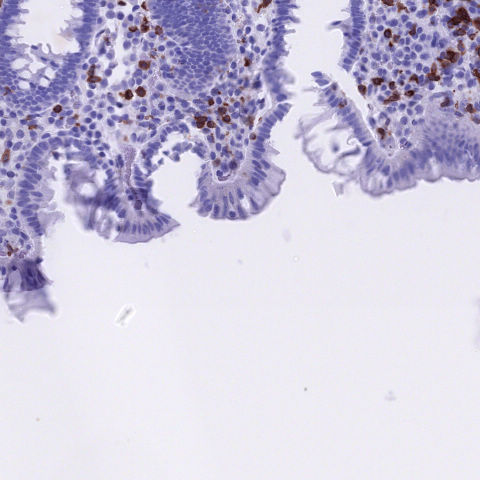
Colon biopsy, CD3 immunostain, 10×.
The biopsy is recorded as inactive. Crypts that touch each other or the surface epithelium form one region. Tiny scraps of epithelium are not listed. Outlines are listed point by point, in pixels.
Epithelium makes up about 50% of the tissue, in 5 regions, 5 cut by the border.
Epithelium:
(301, 0) (275, 2) (270, 48) (262, 71) (271, 106) (251, 137) (246, 163) (236, 178) (219, 183) (213, 174) (211, 154) (206, 144) (185, 124) (164, 123) (137, 155) (130, 183) (143, 207) (132, 209) (115, 172) (81, 141) (61, 136) (41, 141) (28, 152) (22, 163) (14, 196) (18, 215) (34, 250) (21, 260) (6, 260) (0, 256) (0, 293) (23, 295) (46, 290) (52, 284) (42, 267) (44, 252) (41, 239) (47, 237) (53, 226) (64, 217) (56, 209) (54, 190) (50, 187) (50, 183) (56, 180) (57, 170) (49, 164) (51, 158) (65, 160) (61, 171) (66, 202) (74, 207) (84, 229) (94, 231) (104, 239) (109, 239) (115, 231) (113, 240) (144, 243) (161, 238) (177, 227) (178, 222) (160, 209) (161, 202) (152, 193) (154, 181) (151, 175) (165, 157) (179, 162) (181, 155) (188, 151) (201, 161) (196, 176) (197, 194) (192, 203) (200, 216) (244, 221) (261, 213) (279, 194) (286, 178) (285, 171) (271, 160) (279, 151) (270, 138) (273, 127) (283, 120) (292, 106) (288, 100) (295, 95) (285, 88) (287, 84) (294, 84) (295, 78) (284, 68) (283, 59) (288, 55) (285, 36) (294, 31) (286, 26) (300, 23) (293, 11) (299, 9) (296, 2)
(100, 0) (69, 0) (72, 8) (81, 14) (67, 20) (60, 35) (67, 41) (74, 40) (78, 49) (63, 53) (53, 52) (48, 45) (48, 51) (44, 52) (39, 43) (20, 42) (18, 26) (24, 24) (21, 16) (28, 13) (22, 7) (27, 0) (3, 1) (0, 9) (0, 96) (6, 103) (34, 112) (51, 105) (71, 88) (92, 41)
(145, 0) (154, 19) (182, 44) (162, 67) (163, 77) (180, 93) (203, 91) (235, 52) (224, 0)
(311, 74) (317, 85) (304, 90) (318, 94) (313, 105) (323, 111) (308, 120) (301, 117) (295, 137) (320, 173) (353, 182) (376, 199) (412, 189) (420, 180) (430, 184) (443, 178) (479, 180) (479, 131) (461, 119) (446, 94) (429, 108) (413, 146) (389, 156) (378, 147) (359, 110) (338, 84) (320, 70); excluding (334, 116) (337, 122) (327, 128) (325, 132) (340, 132) (347, 130) (349, 134) (346, 139) (346, 143) (353, 144) (354, 147) (348, 150) (341, 151) (339, 143) (334, 138) (332, 138) (329, 143) (330, 151) (335, 155) (335, 158) (330, 167) (327, 164) (323, 164) (321, 162) (321, 148) (316, 148) (313, 150) (310, 150) (308, 148) (309, 144) (316, 137) (316, 134) (309, 135) (308, 133) (317, 124)
(363, 0) (348, 0) (345, 9) (348, 16) (345, 19) (335, 20) (330, 25) (333, 29) (338, 28) (342, 32) (343, 44) (338, 65) (346, 72) (352, 68) (363, 43) (365, 30)